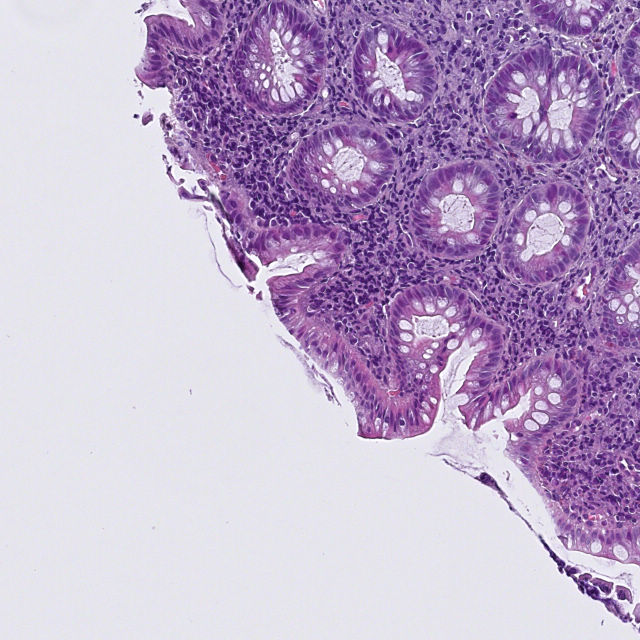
Colon biopsy, H&E, 10×.
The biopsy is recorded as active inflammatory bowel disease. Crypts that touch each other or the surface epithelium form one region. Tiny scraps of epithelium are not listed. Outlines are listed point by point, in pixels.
Epithelium:
213,0 181,0 193,20 192,24 167,14 149,15 143,20 146,24 146,45 141,61 134,68 140,81 151,89 166,87 170,90 173,85 173,50 180,48 197,53 219,40 225,26 224,19
275,0 253,18 230,63 230,79 251,106 280,116 303,109 321,88 327,45 308,14
367,125 338,124 307,138 287,169 294,187 336,212 375,199 394,172 396,160 388,141; excluding 339,150 357,150 363,156 364,167 358,179 346,180 336,174 335,155
381,24 361,37 353,57 353,82 374,114 405,123 430,104 439,74 422,43 397,27; excluding 379,58 388,57 398,68 405,86 405,90 400,96 393,94 380,75 377,67
521,52 487,90 488,127 535,162 575,160 594,136 603,107 597,72 579,54 557,55 546,47
528,0 529,10 539,22 561,34 577,38 593,32 617,1
639,94 620,107 606,128 606,146 612,158 632,171 639,170
639,22 632,29 626,38 623,47 623,52 619,60 620,71 626,82 639,90
167,147 174,160 182,169 200,171 200,166 197,159 193,157 189,158 187,156 187,153 177,146 172,145
179,188 180,198 211,202 226,218 240,248 257,257 263,266 292,254 312,252 314,263 301,271 276,276 268,282 270,299 290,334 343,388 355,409 358,432 362,437 405,439 427,432 435,422 443,397 440,374 450,355 466,344 476,350 461,387 455,393 467,399 458,407 467,428 477,431 483,424 503,416 528,394 528,409 519,418 502,421 509,434 504,456 537,490 564,547 639,566 639,525 601,529 578,523 562,512 558,502 540,483 537,471 544,463 542,450 545,442 572,417 579,400 581,384 568,364 553,358 541,358 490,390 504,353 501,331 474,309 463,291 445,283 427,283 404,292 390,310 388,341 394,370 390,388 385,390 336,331 322,320 305,314 298,306 300,295 310,291 338,268 347,248 339,230 327,225 301,224 265,231 257,225 235,193 227,190 217,198 207,187 210,183 202,179 197,181 203,195 190,194 182,186
479,162 444,167 422,185 411,210 411,227 427,252 457,259 488,243 499,221 502,195 493,174; excluding 445,195 461,194 472,203 474,207 474,223 469,231 454,231 444,225 441,200
570,185 537,188 514,213 502,240 502,258 520,280 537,285 555,279 585,248 590,210 585,197; excluding 543,214 544,232 551,235 556,243 551,250 540,255 533,254 529,259 524,260 522,253 528,247 528,236 531,225 536,217
639,239 613,266 597,299 598,335 617,352 639,348
578,578 581,581 589,581 594,585 598,585 600,589 607,595 614,589 619,599 626,599 631,602 631,592 624,586 617,585 614,587 612,582 597,577 594,578 587,572 581,574
Epithelium makes up about 45% of the tissue, in 14 regions, 7 cut by the border.